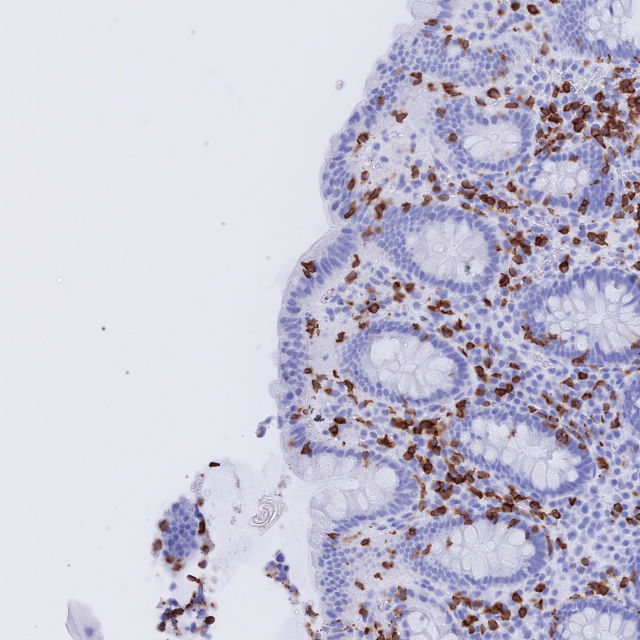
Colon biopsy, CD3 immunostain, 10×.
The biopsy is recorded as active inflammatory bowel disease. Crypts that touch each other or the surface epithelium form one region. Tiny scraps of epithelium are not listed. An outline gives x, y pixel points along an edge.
Epithelium makes up about 55% of the tissue, in 10 regions, 6 cut by the border.
Epithelium:
(458, 0) (413, 0) (412, 21) (396, 27) (386, 56) (365, 82) (364, 98) (330, 139) (319, 186) (330, 228) (299, 258) (277, 315) (277, 378) (270, 390) (290, 471) (321, 486) (308, 503) (318, 639) (354, 639) (353, 616) (370, 580) (403, 572) (453, 590) (513, 588) (537, 576) (553, 549) (539, 526) (497, 509) (438, 516) (382, 542) (364, 537) (365, 527) (413, 508) (422, 480) (389, 455) (325, 438) (308, 407) (320, 358) (313, 305) (363, 252) (424, 287) (460, 297) (482, 295) (501, 272) (503, 245) (485, 216) (428, 198) (381, 200) (365, 188) (360, 166) (368, 141) (381, 128) (402, 125) (422, 91) (428, 94) (422, 127) (452, 163) (479, 175) (529, 162) (534, 116) (516, 107) (490, 109) (467, 93) (507, 81) (533, 54) (533, 44) (513, 36) (474, 46) (456, 37)
(559, 6) (551, 31) (562, 51) (598, 64) (639, 64) (639, 39) (626, 35) (623, 22) (631, 17) (633, 0) (566, 0)
(605, 149) (588, 141) (546, 154) (522, 177) (528, 200) (581, 217) (605, 213) (615, 201) (615, 175)
(339, 350) (337, 371) (352, 390) (401, 408) (448, 403) (471, 380) (468, 362) (451, 342) (408, 320) (364, 322)
(639, 276) (588, 268) (534, 285) (518, 304) (525, 339) (546, 357) (575, 367) (630, 364) (639, 359)
(639, 373) (622, 393) (621, 406) (624, 420) (639, 437)
(185, 498) (175, 501) (164, 512) (156, 527) (159, 535) (151, 545) (153, 553) (173, 570) (184, 568) (195, 557) (207, 535) (204, 515)
(447, 425) (449, 444) (465, 462) (542, 500) (574, 494) (595, 471) (589, 448) (538, 414) (487, 406)
(385, 594) (401, 639) (467, 639) (449, 607) (426, 591) (398, 585)
(549, 627) (550, 639) (639, 639) (639, 613) (607, 598) (578, 596) (555, 613)